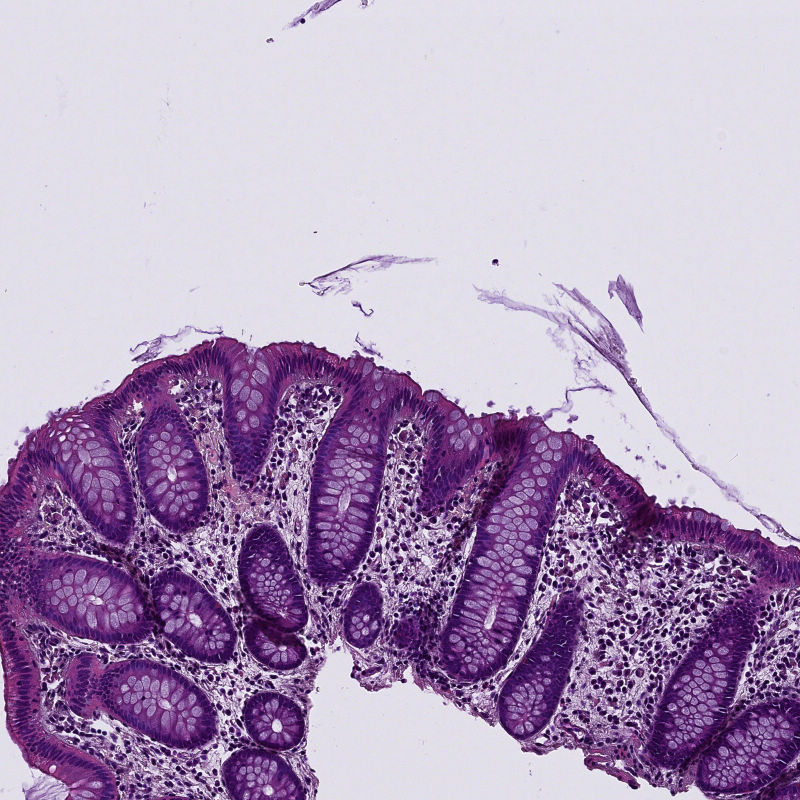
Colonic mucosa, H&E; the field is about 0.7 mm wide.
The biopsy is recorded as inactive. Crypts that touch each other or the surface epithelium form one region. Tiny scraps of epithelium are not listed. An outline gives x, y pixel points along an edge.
Epithelium:
0,489 6,726 26,762 65,787 65,799 115,799 118,790 101,762 46,726 40,672 24,634 26,618 104,644 163,636 188,656 213,665 228,661 236,647 232,619 189,575 163,571 148,595 135,578 110,563 40,552 29,537 33,510 46,484 59,484 109,541 120,544 131,537 138,510 118,432 136,406 145,416 136,438 136,463 148,510 178,534 198,529 210,501 210,479 173,394 181,383 195,381 222,387 226,444 243,480 255,478 263,468 278,406 292,385 319,382 341,396 316,451 309,496 307,566 314,581 325,587 355,571 371,546 389,435 398,420 411,421 425,432 417,502 425,515 438,510 481,467 499,463 479,506 475,540 440,638 445,669 464,682 489,678 513,654 569,479 597,489 639,536 722,547 748,567 759,587 726,603 676,669 645,750 658,767 680,772 692,768 697,786 713,798 760,788 799,754 799,701 794,698 755,705 726,725 766,604 765,591 799,587 798,548 776,545 757,530 738,528 697,507 662,506 585,439 552,430 536,416 471,416 437,390 423,389 365,357 344,357 301,342 252,349 232,338 206,341 185,354 141,366 114,390 51,419 27,438
262,524 243,542 237,563 242,594 251,611 245,640 261,664 276,672 291,671 308,654 302,634 309,610 285,541 275,528
370,583 365,583 354,591 343,613 344,637 356,648 372,646 385,622 383,597 377,587
410,617 405,619 394,631 392,641 395,644 405,647 414,638 416,633 416,625 414,620
574,595 565,595 554,605 541,637 503,685 497,715 505,731 519,741 535,738 550,723 580,641 583,603
71,664 67,700 77,715 88,718 106,713 175,749 191,751 213,739 218,717 212,703 193,682 171,667 149,659 102,667 87,652
255,694 243,708 243,721 259,747 236,752 224,764 222,777 232,799 307,799 302,782 278,754 301,741 306,731 304,713 283,694
799,783 772,787 763,799 799,799
Epithelium makes up about 55% of the tissue, in 8 regions, 3 cut by the border.